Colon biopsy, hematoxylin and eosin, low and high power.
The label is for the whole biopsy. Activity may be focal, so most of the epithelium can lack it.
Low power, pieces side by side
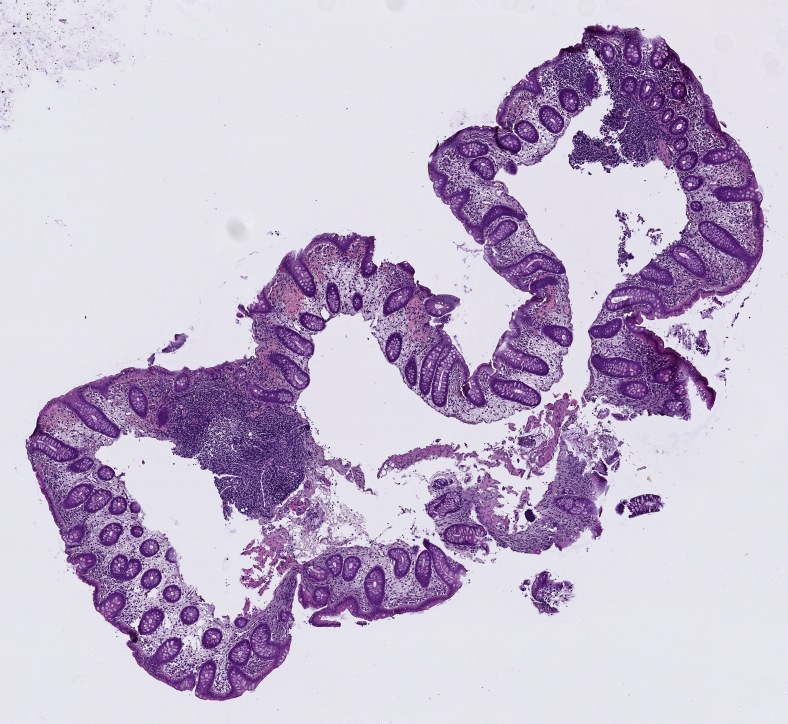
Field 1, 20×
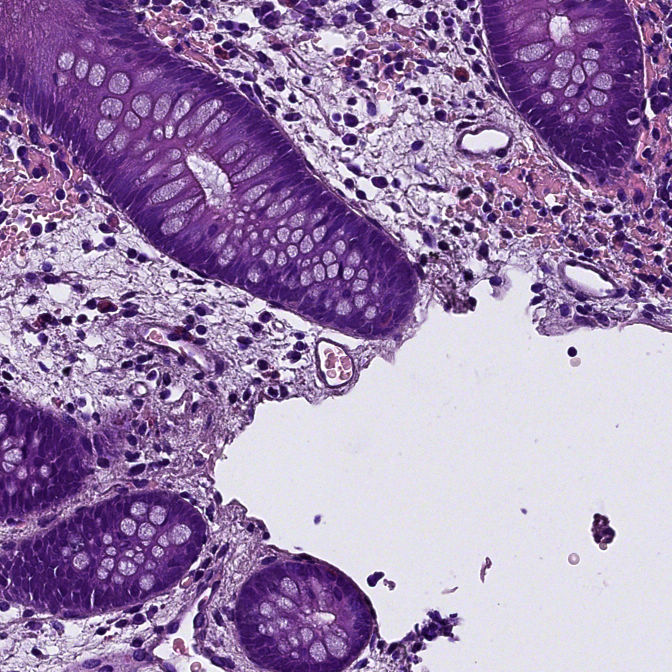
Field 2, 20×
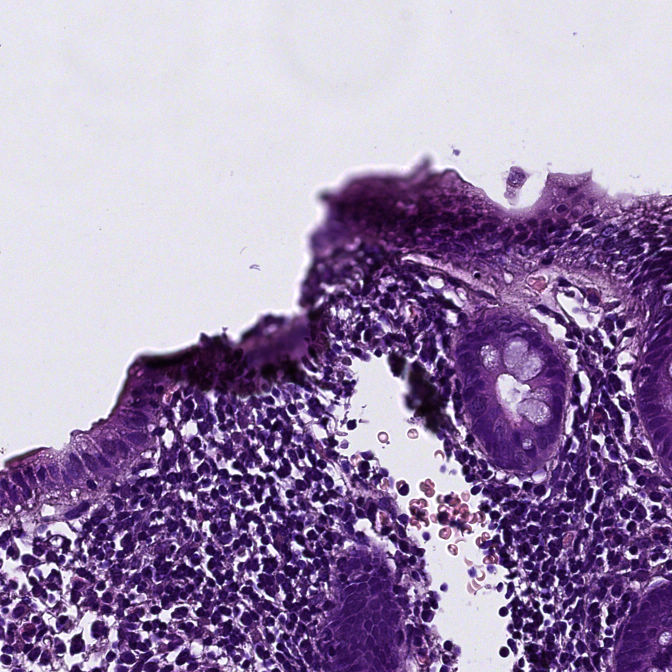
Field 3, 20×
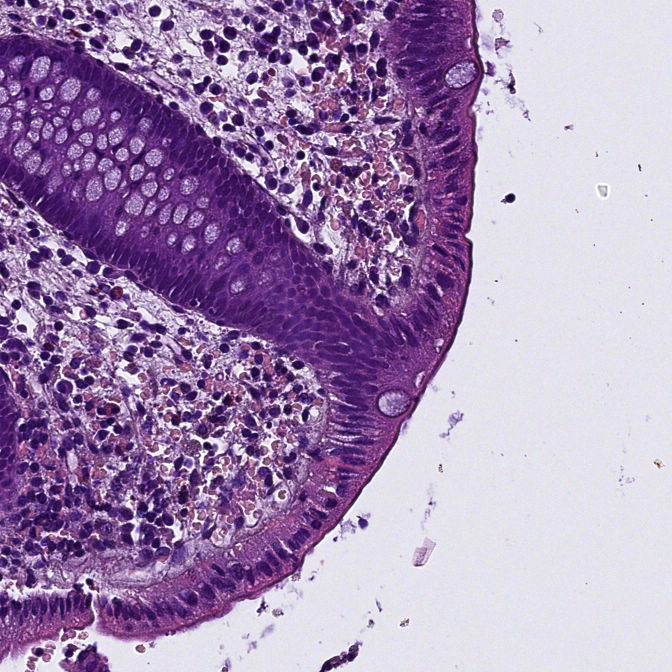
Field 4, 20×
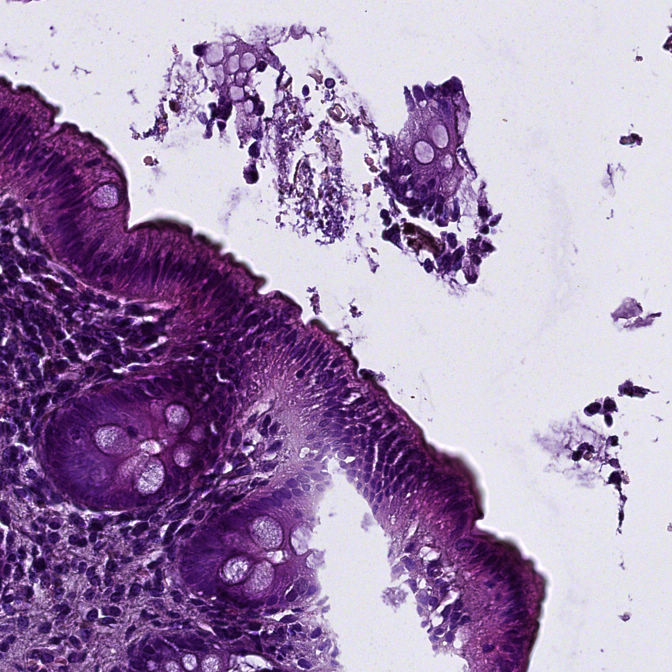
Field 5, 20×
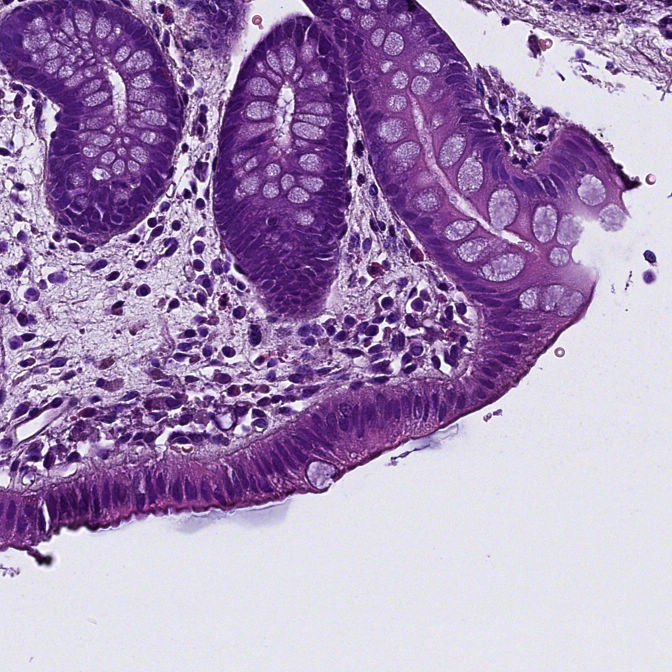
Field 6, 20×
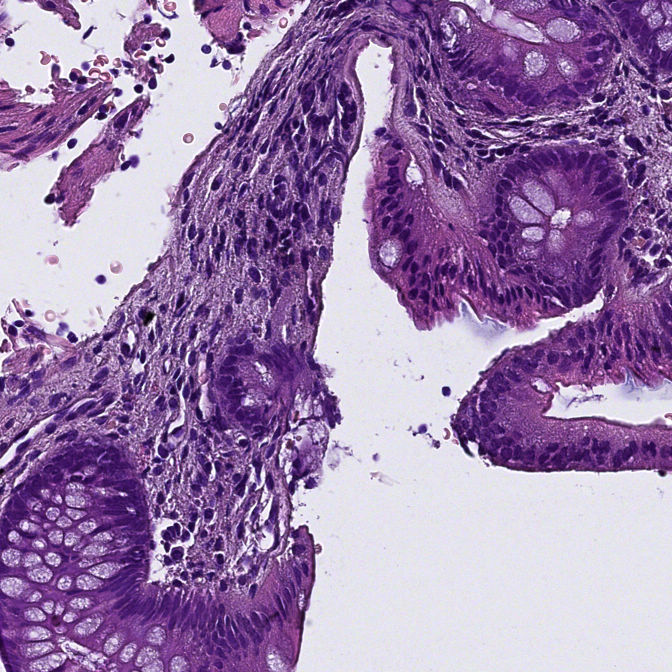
Colonic mucosa without active inflammation.